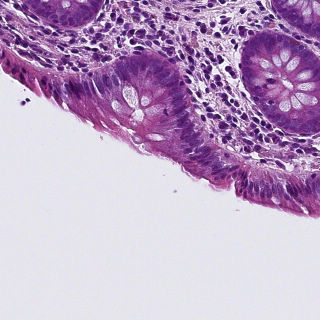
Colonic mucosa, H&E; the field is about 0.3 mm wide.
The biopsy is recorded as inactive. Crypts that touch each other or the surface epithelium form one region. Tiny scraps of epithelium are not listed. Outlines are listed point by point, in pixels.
Epithelium:
0,43 1,69 36,95 246,201 319,217 319,170 265,168 222,148 198,120 182,76 168,61 142,53 86,73 57,74
21,0 46,23 64,29 75,29 90,22 104,0
257,34 243,47 240,62 250,96 280,128 303,136 318,132 319,58 282,33
271,0 277,13 287,23 306,35 319,39 319,0
Epithelium makes up about 50% of the tissue, in 4 regions, 4 cut by the border.